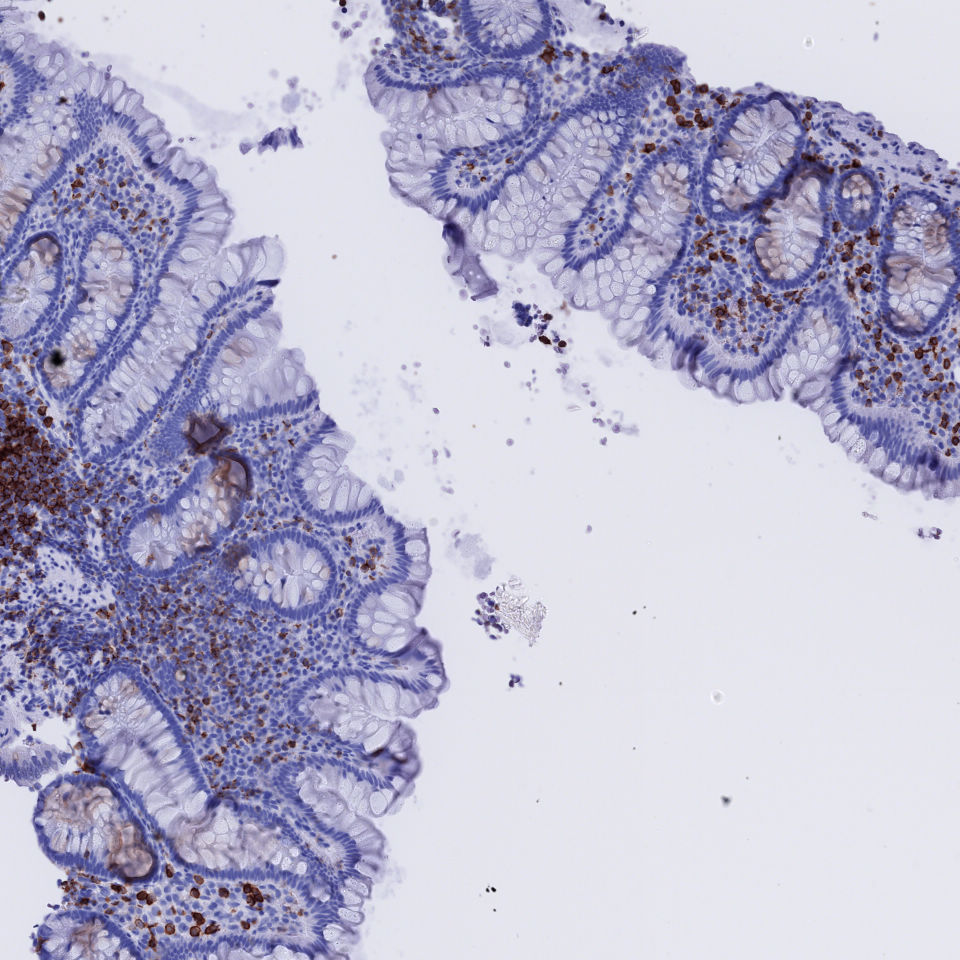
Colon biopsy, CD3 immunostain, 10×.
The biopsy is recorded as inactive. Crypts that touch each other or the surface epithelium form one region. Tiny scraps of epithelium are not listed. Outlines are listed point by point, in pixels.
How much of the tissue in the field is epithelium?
About 60%.
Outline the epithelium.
0,0 0,69 10,88 10,111 0,124 0,267 36,205 106,136 128,146 178,207 175,237 143,313 88,389 82,386 140,291 141,259 125,231 105,219 85,229 75,293 35,350 49,396 66,402 80,395 74,439 82,455 101,463 135,443 187,381 224,307 277,287 282,270 266,274 270,244 263,237 225,245 234,212 215,172 173,143 141,93 35,33 20,7 33,0
298,126 294,124 280,126 267,132 259,141 259,152 276,152 284,146 293,150 301,149 303,147 303,139 299,135
366,65 368,98 389,124 382,141 391,188 442,223 449,271 478,298 497,292 483,256 516,262 533,256 569,306 599,313 626,347 652,361 668,358 674,372 738,405 779,400 787,388 792,401 819,417 830,441 884,484 935,499 959,498 959,459 940,454 911,417 852,402 851,306 838,291 810,296 754,361 727,358 712,338 669,309 670,281 686,254 699,198 717,222 756,214 748,251 773,288 799,287 823,265 832,236 829,189 835,174 824,163 800,158 808,127 785,95 772,92 737,104 702,165 692,141 673,137 636,172 623,221 600,245 582,252 580,228 622,169 649,93 686,64 683,55 660,45 640,49 613,84 561,112 519,164 479,192 456,187 454,165 530,131 542,103 532,74 490,66 416,83 393,76 377,60
459,2 457,16 465,38 487,56 495,59 529,56 550,39 553,18 547,0
52,231 30,237 0,279 0,332 11,340 37,334 58,307 66,252
862,166 844,172 835,189 835,206 839,218 853,231 867,230 876,222 882,200 878,179 872,171
910,188 891,201 878,264 883,323 916,339 947,316 959,293 959,218 933,192
272,298 241,311 215,338 190,392 152,438 158,463 177,465 233,426 300,414 317,400 301,353 277,349 283,321
329,417 290,458 291,494 316,521 370,521 380,531 386,558 379,573 353,595 344,631 365,653 411,668 403,677 334,668 306,679 287,697 301,726 350,749 376,770 309,755 285,761 273,776 282,797 334,844 335,863 319,855 287,819 213,792 172,712 130,668 106,669 77,703 80,744 93,765 117,784 74,772 52,781 35,803 39,845 62,867 129,885 157,877 158,855 120,787 177,864 206,878 288,888 310,914 305,938 229,933 168,943 160,959 350,959 362,939 365,902 387,869 387,839 374,820 399,811 422,770 416,734 401,719 432,709 448,685 442,647 416,621 432,574 431,545 424,529 406,525 345,468 347,437
246,457 233,449 212,453 166,501 129,518 118,538 129,568 162,579 213,552 236,528 252,497 253,470
207,578 209,589 234,603 303,621 322,610 335,594 338,565 320,540 296,529 281,529 228,551
75,754 53,745 0,749 0,778 20,785 34,782 62,768
149,662 155,679 167,694 184,698 193,692 196,676 184,664 162,655 154,657
35,940 40,959 146,959 118,925 92,911 47,916